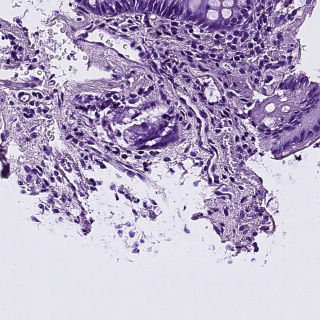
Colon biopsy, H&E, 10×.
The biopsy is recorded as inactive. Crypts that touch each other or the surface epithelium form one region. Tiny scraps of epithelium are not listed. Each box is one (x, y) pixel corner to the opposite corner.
Epithelium makes up about 15% of the tissue, in 3 regions, 2 cut by the border.
Epithelium:
(74, 0) to (254, 32)
(131, 112) to (180, 151)
(249, 74) to (319, 158)